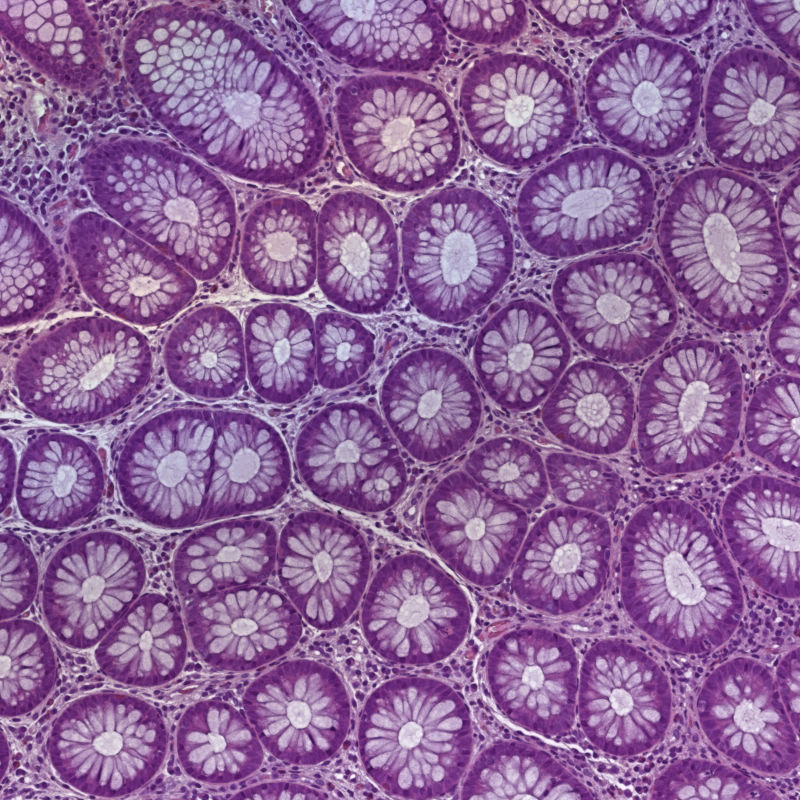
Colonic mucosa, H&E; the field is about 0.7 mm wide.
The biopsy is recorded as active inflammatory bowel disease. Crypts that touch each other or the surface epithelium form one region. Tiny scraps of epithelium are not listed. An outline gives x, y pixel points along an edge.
Epithelium:
(0, 0) (0, 34) (32, 65) (70, 89) (94, 87) (104, 61) (95, 24) (81, 0)
(138, 17) (124, 46) (125, 70) (139, 100) (213, 166) (265, 185) (290, 184) (319, 163) (327, 133) (314, 93) (248, 31) (182, 5)
(282, 0) (327, 53) (356, 67) (397, 73) (429, 70) (443, 54) (447, 30) (499, 45) (517, 38) (528, 22) (522, 0)
(341, 89) (340, 136) (369, 182) (403, 194) (425, 190) (452, 172) (461, 137) (441, 90) (415, 78) (381, 75) (354, 78)
(497, 54) (464, 78) (462, 114) (487, 156) (509, 168) (528, 167) (569, 141) (578, 122) (576, 98) (567, 78) (549, 62)
(531, 0) (550, 24) (572, 38) (606, 34) (616, 26) (624, 6) (641, 27) (680, 37) (701, 28) (716, 0)
(636, 36) (594, 63) (585, 87) (589, 112) (613, 143) (643, 157) (662, 158) (690, 141) (699, 119) (703, 81) (688, 51)
(734, 51) (709, 79) (706, 142) (728, 165) (778, 172) (799, 158) (799, 75) (767, 52)
(744, 0) (763, 33) (782, 52) (799, 62) (799, 0)
(0, 196) (0, 328) (33, 321) (47, 311) (58, 295) (62, 273) (58, 257) (39, 226)
(108, 141) (85, 156) (83, 173) (113, 220) (79, 216) (68, 236) (70, 254) (103, 310) (159, 325) (191, 301) (193, 276) (207, 281) (224, 269) (236, 205) (225, 184) (192, 158) (156, 141)
(515, 249) (503, 213) (477, 190) (425, 198) (410, 210) (401, 240) (379, 202) (346, 191) (318, 213) (294, 197) (261, 202) (244, 227) (240, 266) (266, 294) (294, 297) (317, 283) (327, 299) (363, 315) (389, 303) (402, 271) (416, 307) (453, 323) (504, 286); excluding (452, 234) (468, 235) (475, 246) (476, 263) (468, 275) (459, 281) (450, 280) (444, 270) (444, 250)
(648, 171) (602, 147) (563, 156) (536, 173) (520, 193) (517, 214) (525, 239) (538, 252) (560, 259) (634, 240) (654, 215); excluding (565, 211) (567, 199) (581, 190) (604, 190) (610, 197) (609, 203) (601, 212) (585, 220) (571, 216)
(574, 262) (553, 287) (555, 308) (573, 338) (594, 356) (623, 365) (653, 354) (674, 330) (678, 313) (659, 270) (625, 252)
(702, 169) (674, 188) (660, 222) (660, 249) (678, 290) (700, 315) (726, 330) (748, 332) (781, 304) (790, 284) (788, 262) (799, 270) (799, 173) (774, 204) (749, 178); excluding (714, 217) (724, 218) (736, 236) (738, 273) (734, 279) (729, 278) (712, 261) (707, 249) (706, 226)
(145, 336) (107, 318) (80, 318) (46, 334) (14, 369) (22, 402) (36, 416) (59, 424) (115, 414) (149, 382) (153, 357)
(375, 343) (356, 319) (338, 312) (315, 316) (267, 303) (242, 325) (226, 309) (207, 306) (172, 332) (164, 362) (174, 385) (191, 396) (228, 398) (248, 379) (258, 394) (286, 405) (315, 385) (336, 390) (356, 382) (373, 363)
(466, 365) (438, 349) (403, 358) (381, 389) (385, 421) (359, 403) (329, 405) (298, 437) (297, 464) (306, 485) (324, 501) (358, 512) (393, 507) (407, 488) (408, 473) (392, 434) (416, 459) (432, 463) (463, 448) (481, 426) (482, 400)
(799, 477) (799, 291) (768, 338) (773, 357) (793, 375) (762, 386) (743, 422) (739, 364) (708, 340) (688, 339) (663, 354) (645, 374) (638, 404) (618, 371) (591, 361) (569, 366) (569, 339) (553, 314) (531, 300) (511, 302) (473, 341) (473, 364) (488, 395) (516, 412) (543, 403) (550, 432) (575, 449) (611, 455) (635, 430) (647, 467) (663, 476) (689, 474) (720, 461) (743, 422) (754, 454)
(0, 435) (0, 513) (15, 498) (28, 522) (59, 530) (88, 517) (101, 502) (105, 471) (92, 445) (74, 435) (48, 433) (18, 460) (13, 445)
(118, 463) (126, 504) (145, 522) (170, 530) (273, 507) (292, 478) (278, 432) (229, 410) (180, 408) (156, 416) (128, 440)
(362, 534) (316, 510) (293, 518) (280, 536) (253, 519) (193, 533) (174, 557) (173, 577) (202, 659) (223, 671) (249, 671) (290, 651) (303, 619) (322, 631) (342, 626) (372, 567)
(493, 439) (431, 495) (429, 543) (477, 585) (499, 584) (515, 565) (512, 588) (521, 602) (555, 616) (581, 610) (611, 573) (611, 528) (593, 510) (616, 506) (619, 475) (596, 459) (543, 457) (520, 439)
(654, 503) (633, 517) (621, 541) (624, 608) (636, 626) (676, 652) (711, 651) (742, 618) (739, 578) (696, 508) (681, 500); excluding (670, 556) (679, 556) (698, 580) (704, 594) (698, 601) (684, 603) (669, 590) (667, 560)
(755, 475) (734, 487) (724, 503) (731, 552) (764, 591) (799, 598) (799, 486)
(0, 534) (0, 716) (11, 718) (29, 713) (44, 701) (57, 680) (58, 665) (43, 629) (19, 618) (37, 591) (37, 561) (20, 538)
(70, 541) (44, 577) (51, 630) (70, 647) (96, 647) (104, 673) (150, 688) (176, 678) (188, 655) (183, 622) (169, 598) (142, 593) (146, 569) (136, 546) (107, 531)
(406, 554) (378, 572) (362, 605) (361, 626) (380, 656) (420, 667) (444, 659) (462, 643) (471, 609) (444, 571) (421, 555)
(494, 645) (486, 678) (498, 708) (515, 724) (553, 736) (572, 726) (577, 711) (595, 746) (624, 758) (665, 736) (671, 689) (660, 666) (635, 646) (603, 640) (580, 666) (569, 642) (541, 627) (514, 630)
(102, 691) (75, 701) (54, 722) (47, 748) (63, 780) (87, 794) (116, 799) (157, 773) (169, 732) (160, 711) (146, 701)
(342, 680) (316, 661) (294, 660) (256, 680) (241, 710) (218, 698) (196, 703) (179, 723) (182, 766) (197, 780) (220, 785) (257, 770) (265, 749) (300, 766) (332, 758) (350, 725)
(395, 679) (375, 691) (361, 712) (357, 745) (362, 765) (390, 794) (435, 798) (457, 785) (470, 761) (475, 741) (470, 712) (462, 697) (443, 682) (417, 676); excluding (409, 723) (417, 724) (422, 731) (422, 735) (419, 742) (412, 747) (403, 746) (400, 742) (401, 730)
(461, 793) (461, 799) (596, 799) (549, 754) (513, 741) (498, 742) (483, 752)
(651, 799) (782, 799) (739, 772) (700, 759) (685, 759) (672, 765) (655, 782)
(799, 647) (781, 661) (775, 675) (754, 660) (739, 658) (706, 680) (697, 711) (707, 737) (723, 754) (772, 775) (797, 766)
(231, 799) (327, 799) (327, 798) (322, 793) (316, 791) (306, 785) (302, 785) (292, 781) (278, 781) (277, 782) (263, 783) (258, 786) (248, 788) (241, 791)
Epithelium makes up about 75% of the tissue, in 36 regions, 17 cut by the border.